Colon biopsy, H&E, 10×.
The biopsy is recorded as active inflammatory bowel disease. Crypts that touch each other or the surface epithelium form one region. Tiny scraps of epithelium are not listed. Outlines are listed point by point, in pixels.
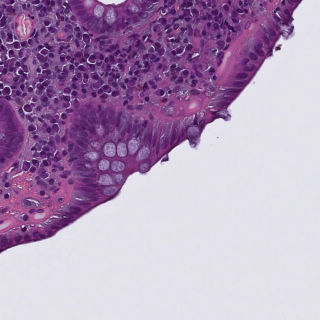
Epithelium:
(0, 99) (0, 172) (17, 157) (26, 136) (12, 107)
(303, 0) (274, 0) (232, 48) (207, 103) (186, 118) (152, 121) (131, 114) (123, 106) (97, 102) (80, 106) (73, 114) (67, 138) (71, 174) (68, 201) (41, 221) (0, 234) (0, 254) (54, 236) (115, 198) (131, 175) (167, 161) (170, 152) (184, 142) (196, 142) (249, 85)
(69, 0) (79, 21) (87, 29) (105, 37) (126, 35) (146, 28) (161, 0) (125, 0) (120, 3) (104, 3) (99, 0)
Epithelium makes up about 35% of the tissue, in 3 regions, 3 cut by the border.